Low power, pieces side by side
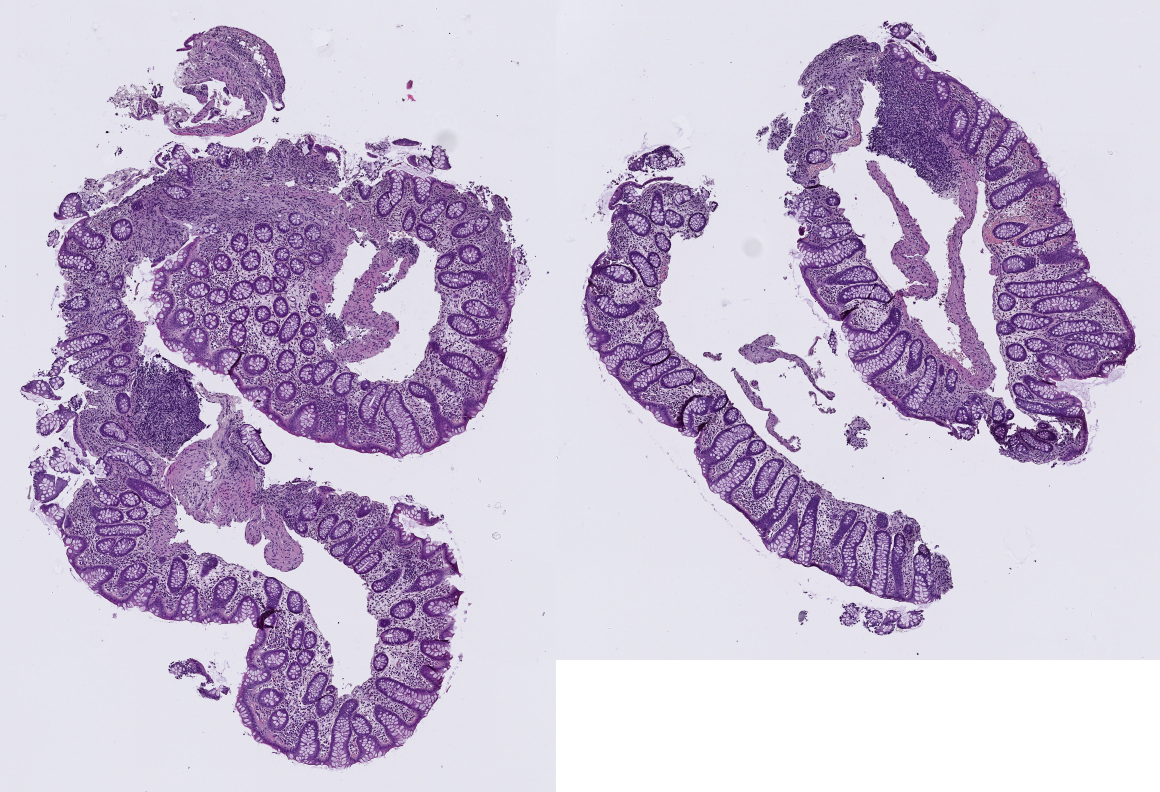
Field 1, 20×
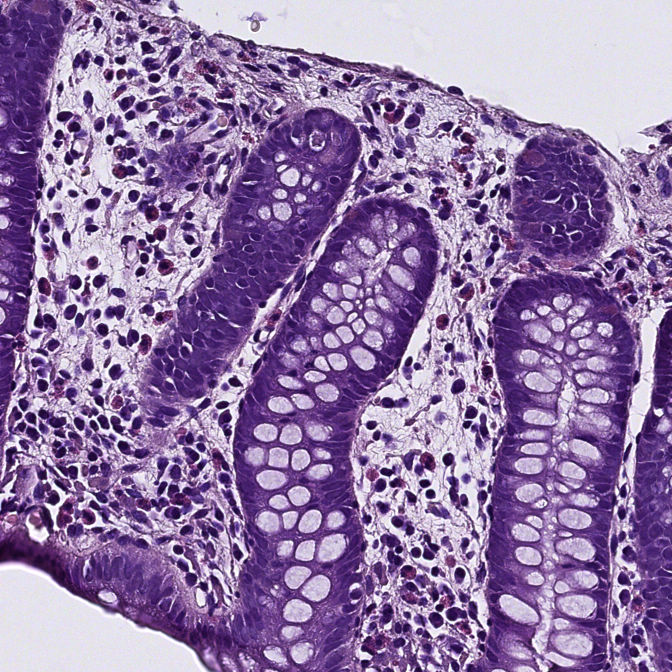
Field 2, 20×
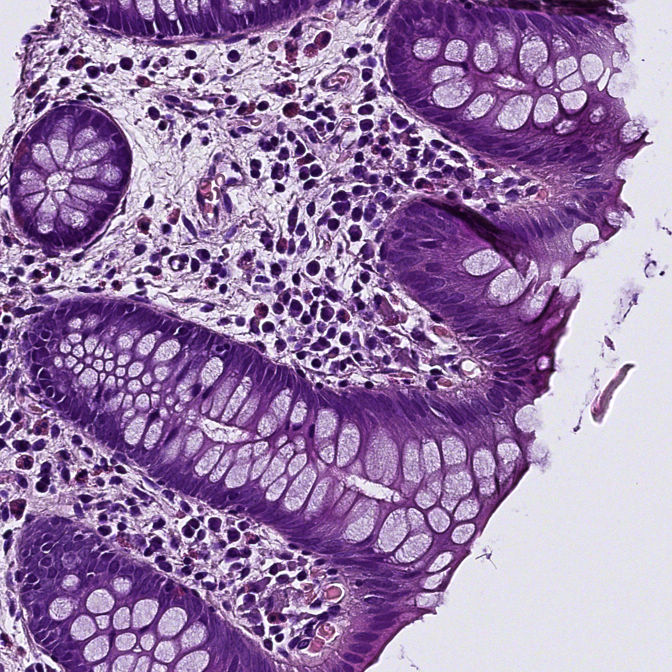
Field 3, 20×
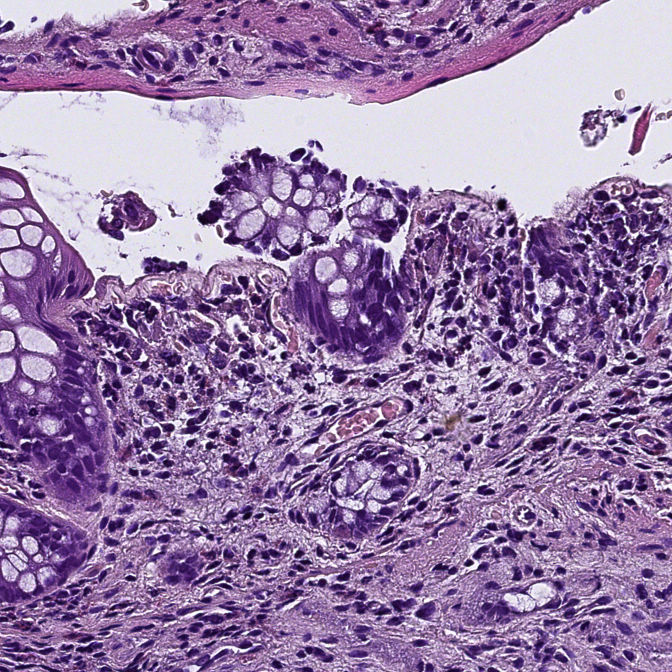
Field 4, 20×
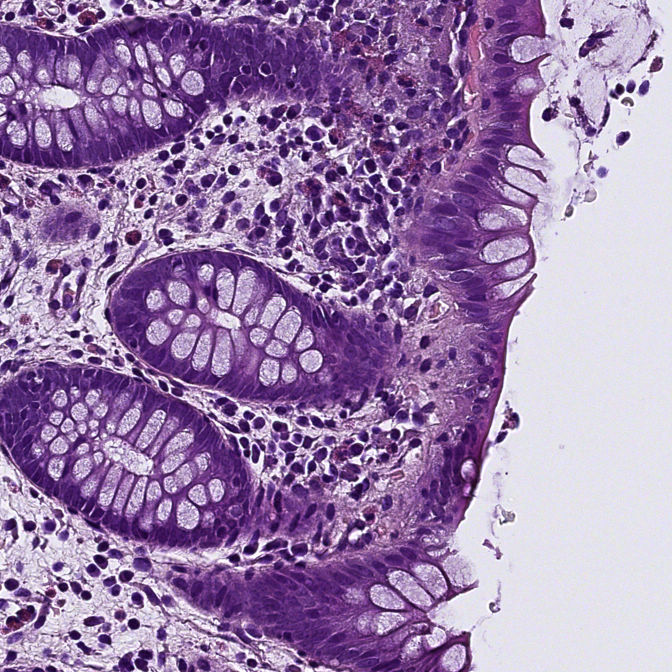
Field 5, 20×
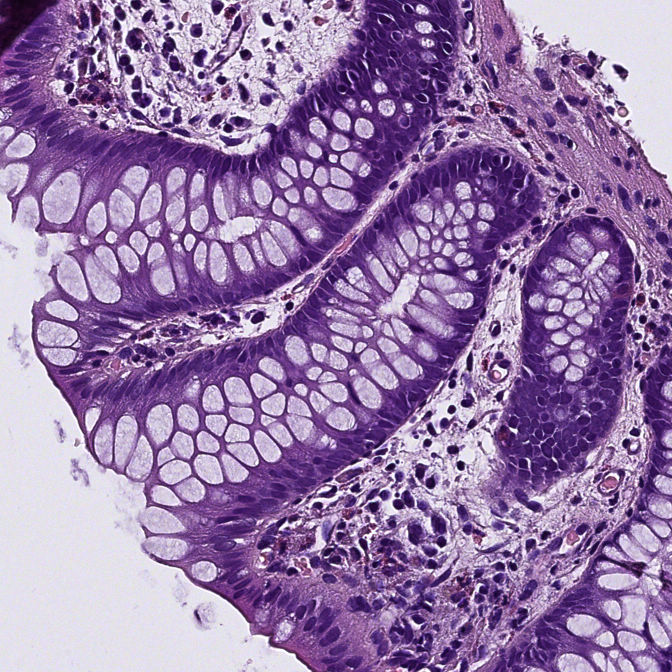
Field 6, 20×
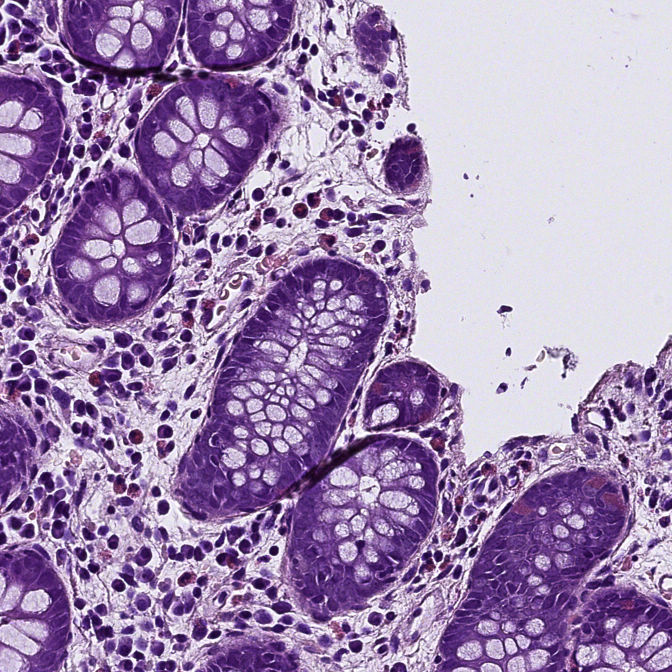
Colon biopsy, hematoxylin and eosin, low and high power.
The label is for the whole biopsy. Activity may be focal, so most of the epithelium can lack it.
Inactive: the epithelium is free of neutrophils.